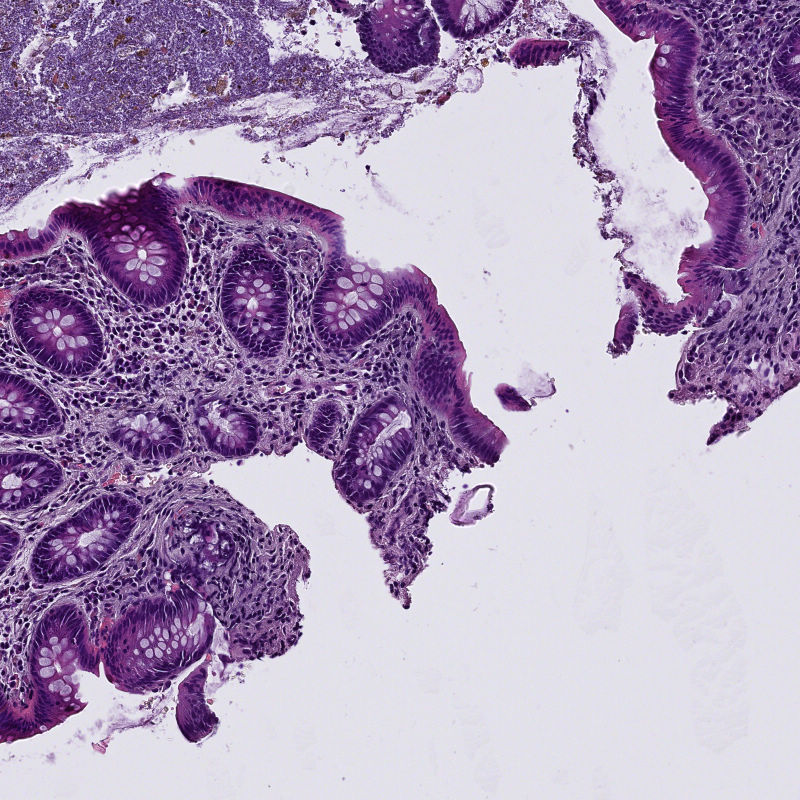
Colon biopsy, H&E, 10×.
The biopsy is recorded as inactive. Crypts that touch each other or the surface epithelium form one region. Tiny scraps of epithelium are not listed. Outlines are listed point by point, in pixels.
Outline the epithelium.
363,13 357,27 369,61 379,70 402,74 438,58 441,39 425,0 382,0
431,0 443,28 452,36 463,40 471,40 492,32 511,15 518,0
510,54 513,62 521,68 555,66 567,48 568,42 567,40 524,40 518,43
592,0 631,40 653,40 656,48 649,69 658,125 672,153 702,185 711,230 708,241 689,247 682,255 680,301 668,300 637,275 625,275 623,286 634,298 624,303 614,329 613,350 619,354 632,346 642,323 657,334 671,336 689,324 707,327 728,314 732,299 741,296 751,282 750,197 739,162 700,120 693,80 700,43 692,26 669,11 647,9 629,0
799,22 781,44 771,65 777,87 784,95 799,100
0,233 0,261 39,255 66,236 79,236 103,274 127,298 156,309 172,302 184,281 189,257 178,227 184,205 212,208 241,222 299,225 325,247 324,273 311,313 319,341 334,353 346,353 403,310 413,311 422,330 411,363 417,393 447,422 453,439 481,461 494,465 508,444 506,435 471,401 466,350 433,282 413,265 411,270 383,272 351,255 340,216 327,208 209,176 187,178 177,187 162,173 139,189 110,194 100,205 69,202 39,227
244,243 233,254 222,281 222,316 229,332 251,359 274,364 287,339 288,282 284,269 257,243
0,370 0,433 38,438 62,427 60,409 45,391 23,376
21,293 13,305 13,328 28,354 68,377 93,372 103,358 105,344 100,327 86,306 63,292 44,287
60,467 35,452 0,453 0,510 8,514 19,513 52,496 65,480
135,502 106,494 53,527 31,557 33,577 52,586 99,570 133,533 139,519
111,422 111,441 133,457 152,463 175,457 185,443 177,419 161,410 130,409
200,400 194,411 194,423 209,449 230,459 248,456 260,437 260,426 254,416 217,393
333,400 324,400 319,404 306,431 306,440 313,453 323,452 342,420 343,415 340,407
397,395 386,397 370,408 351,430 343,462 332,474 339,491 349,501 361,504 381,496 414,452 417,415
496,388 495,392 501,403 508,409 517,411 526,410 530,407 527,402 517,394 514,388 506,384 501,384
4,522 0,522 0,577 9,568 20,543 16,530
226,525 202,516 184,517 181,533 192,551 184,581 163,596 138,602 98,645 76,605 52,608 36,627 28,648 33,702 23,706 9,702 0,678 0,744 45,733 82,710 78,672 103,674 117,689 137,695 163,691 180,671 209,651 217,626 207,581 226,567 237,549
206,660 180,685 177,696 177,726 182,735 191,742 207,736 218,723 218,718 207,701 209,662
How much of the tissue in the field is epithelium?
About 35%.